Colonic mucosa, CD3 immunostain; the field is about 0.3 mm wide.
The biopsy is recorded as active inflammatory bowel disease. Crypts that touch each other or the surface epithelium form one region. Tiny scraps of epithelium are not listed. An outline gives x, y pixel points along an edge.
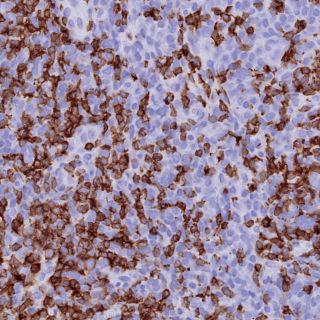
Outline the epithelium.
There is no epithelium in this field.